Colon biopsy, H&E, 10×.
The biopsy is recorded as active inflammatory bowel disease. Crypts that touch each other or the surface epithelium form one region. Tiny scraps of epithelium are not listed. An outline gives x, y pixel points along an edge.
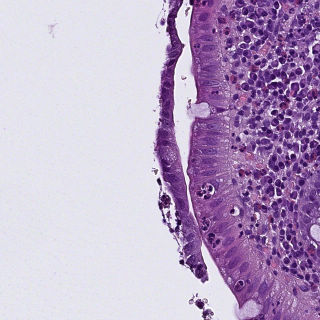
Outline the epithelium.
172,0 167,23 170,44 161,76 155,152 174,201 182,236 183,264 198,279 207,280 204,247 239,309 255,307 255,313 245,319 319,319 285,292 255,261 238,228 236,196 228,166 226,95 215,34 215,13 221,0 190,1 188,38 197,113 190,129 185,166 182,163 175,129 174,90 175,70 184,48 176,18 184,0
319,168 302,197 298,224 301,239 319,266
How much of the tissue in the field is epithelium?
About 40%.